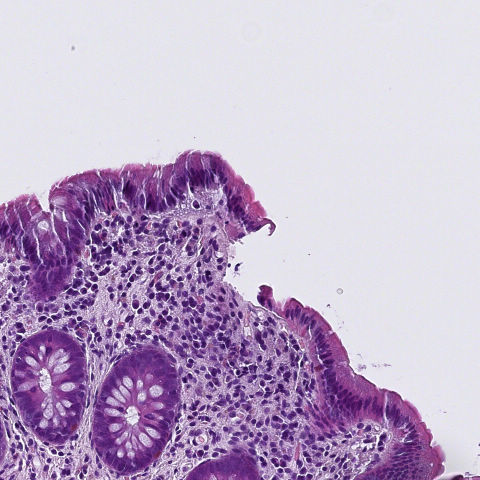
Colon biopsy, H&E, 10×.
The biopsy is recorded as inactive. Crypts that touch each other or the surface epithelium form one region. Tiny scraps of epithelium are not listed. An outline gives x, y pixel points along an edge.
Epithelium:
275,225 251,188 221,157 194,152 165,166 129,164 77,174 52,189 46,210 33,196 3,205 0,251 28,265 28,289 42,300 64,289 92,224 115,209 152,215 170,211 190,196 221,193 231,221 239,228 255,232 269,224 271,233
50,329 20,345 10,382 27,426 45,442 60,445 80,425 89,374 81,346 68,334
152,346 125,357 104,381 94,403 94,447 109,467 126,476 147,468 162,454 181,399 176,368 163,351
260,287 259,302 302,341 311,357 318,383 314,423 340,429 373,421 389,432 383,461 356,479 479,479 444,478 442,456 417,410 392,390 378,388 356,374 340,339 317,311 294,298 277,301 271,288
258,466 250,455 234,452 198,466 186,479 261,479
Epithelium makes up about 40% of the tissue, in 5 regions, 3 cut by the border.